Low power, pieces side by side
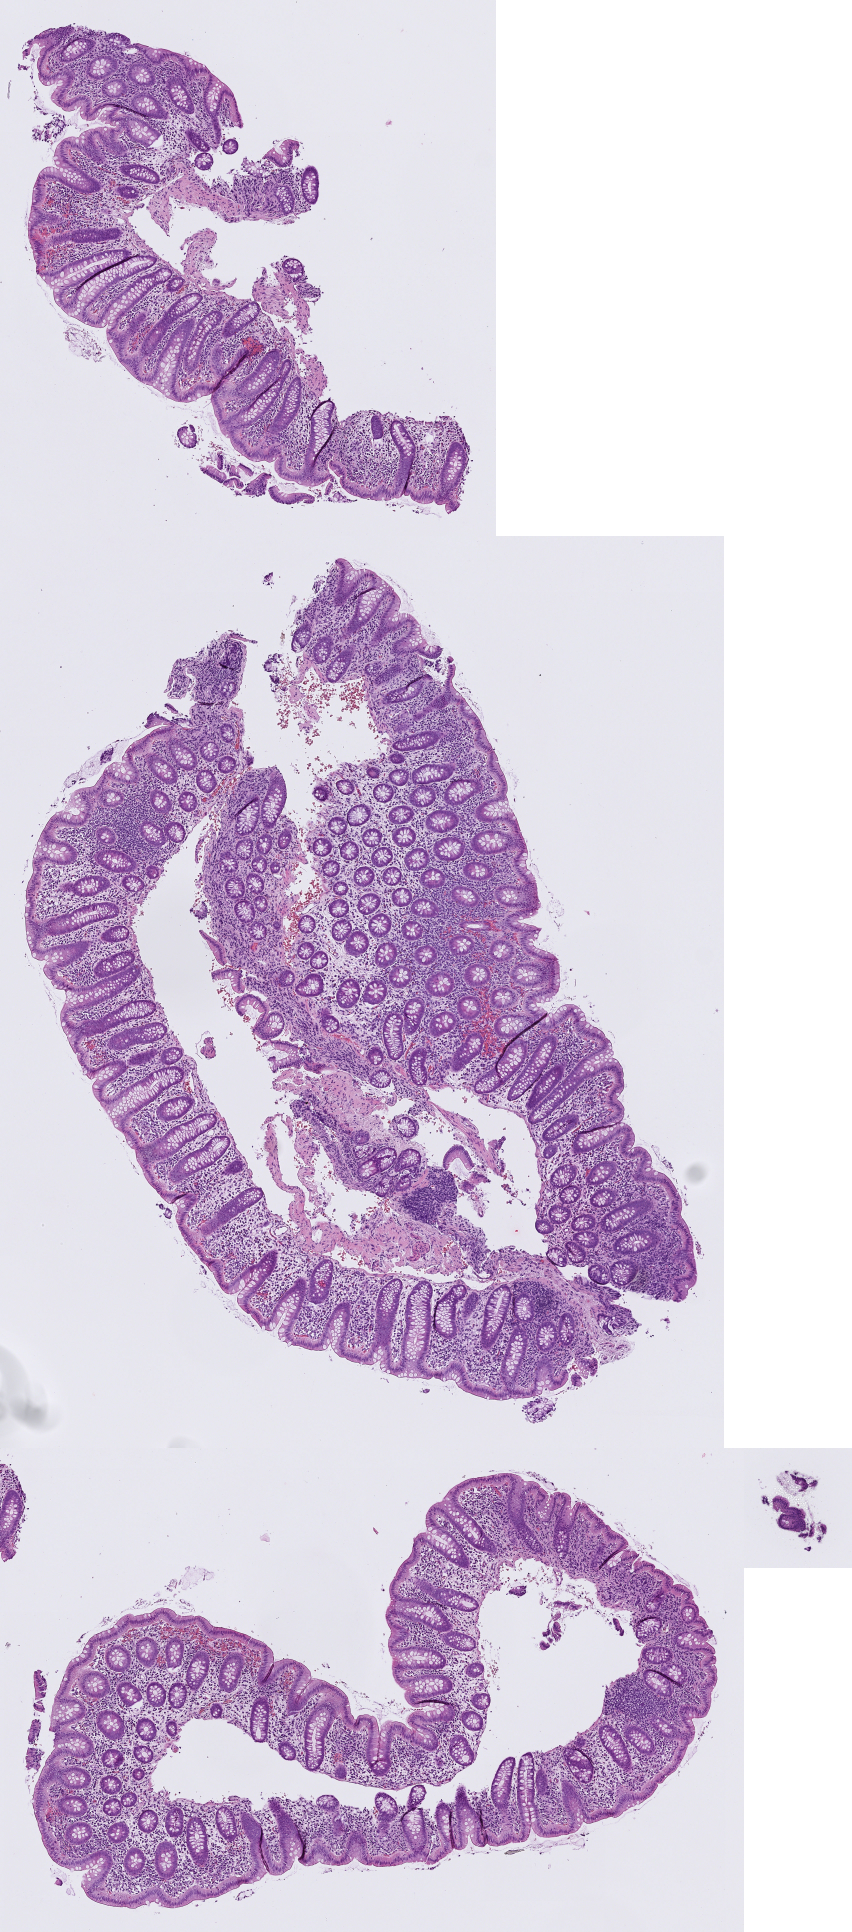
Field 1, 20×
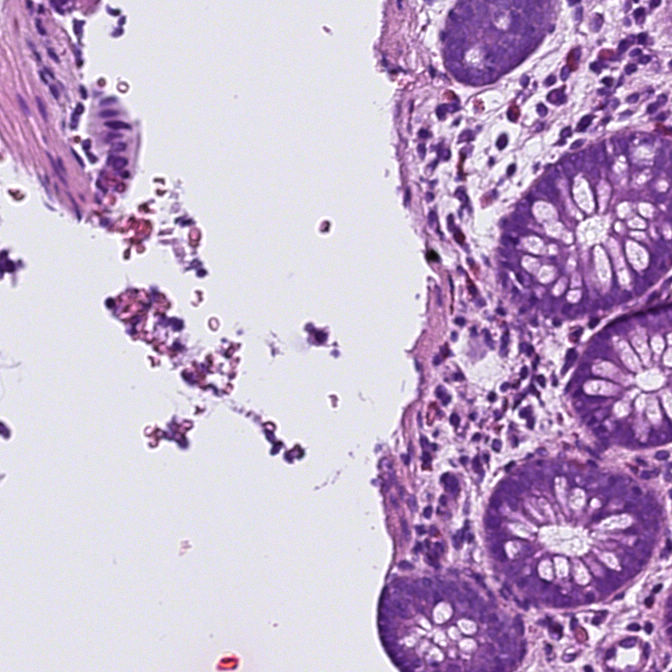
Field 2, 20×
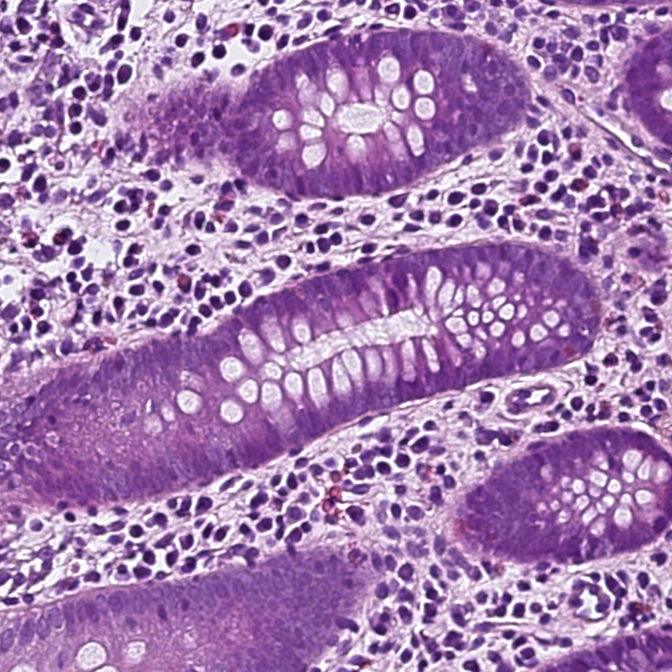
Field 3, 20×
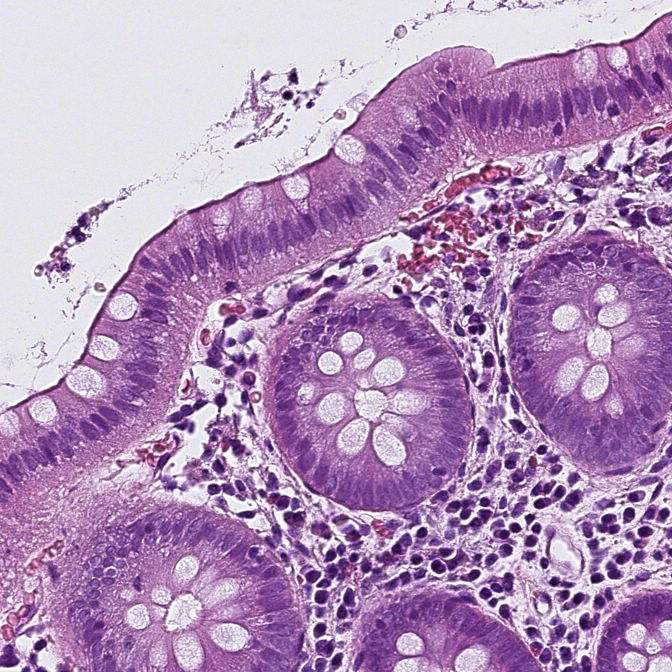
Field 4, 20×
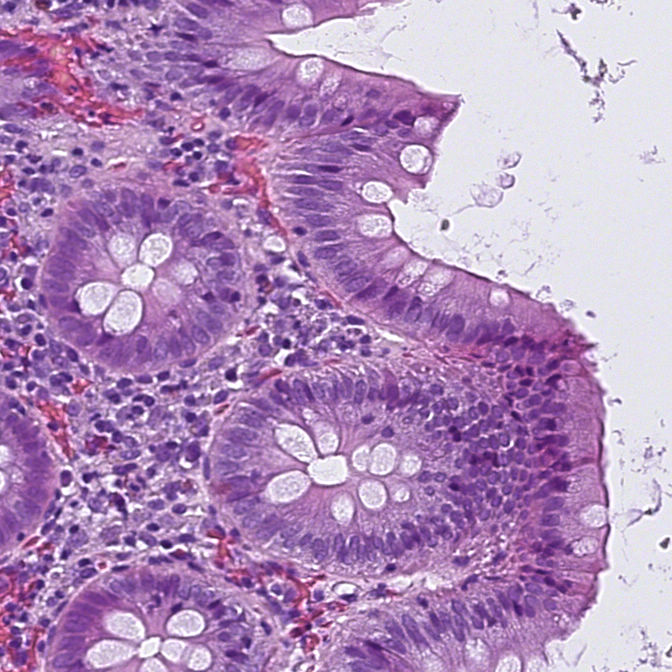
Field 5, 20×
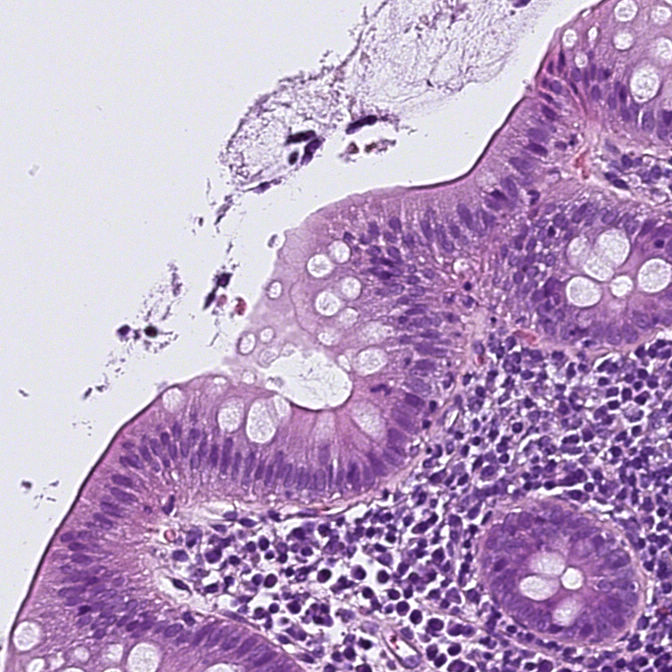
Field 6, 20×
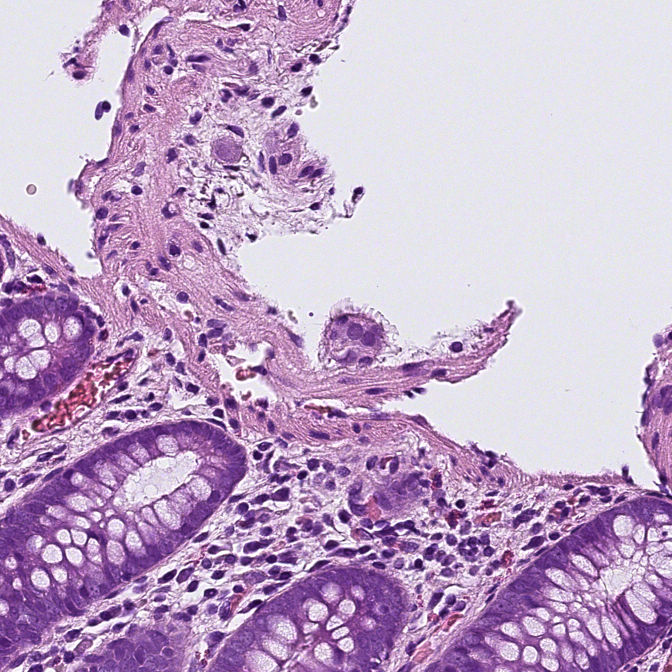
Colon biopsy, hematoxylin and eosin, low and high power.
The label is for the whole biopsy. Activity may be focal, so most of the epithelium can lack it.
Inactive: the epithelium is free of neutrophils.